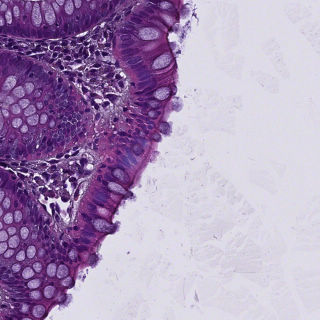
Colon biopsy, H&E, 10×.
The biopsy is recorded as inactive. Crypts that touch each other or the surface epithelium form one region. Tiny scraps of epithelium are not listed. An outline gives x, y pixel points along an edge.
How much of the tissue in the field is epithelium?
About 70%.
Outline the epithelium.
0,50 0,158 42,159 87,141 94,115 78,90 29,58
184,0 142,0 118,30 115,53 128,93 72,226 59,231 47,210 0,168 0,319 46,319 115,232 120,208 169,130 178,89 171,34 185,16
0,35 38,40 80,34 133,0 0,0